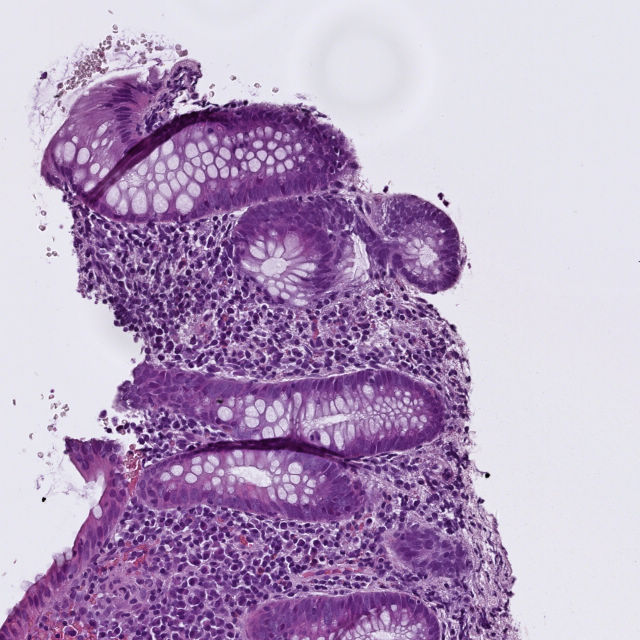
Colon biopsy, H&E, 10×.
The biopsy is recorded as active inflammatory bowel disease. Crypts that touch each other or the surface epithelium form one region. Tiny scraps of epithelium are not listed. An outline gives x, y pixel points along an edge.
Epithelium:
43,156 48,185 68,185 92,209 126,224 183,224 249,206 228,239 227,255 267,297 306,309 340,289 362,286 350,274 359,247 372,280 390,266 433,294 451,288 461,274 454,223 416,195 387,199 381,231 335,198 270,201 327,187 357,168 344,137 308,115 269,104 203,110 145,135 143,114 169,76 155,66 146,76 113,78 82,95
442,399 422,382 388,369 260,383 144,361 117,387 120,409 168,406 234,439 172,455 131,479 119,443 70,439 65,450 86,483 100,482 102,492 72,545 10,612 0,639 31,639 66,585 112,533 131,496 157,509 206,504 303,522 347,518 367,494 361,482 329,459 401,452 431,441 446,423; excluding 232,470 239,467 255,468 265,472 270,478 271,482 267,486 262,486 248,481 242,476 233,474
441,637 437,618 424,604 406,594 389,591 360,592 343,597 312,595 273,601 254,614 247,624 251,639
390,540 390,546 399,560 422,574 435,578 451,578 467,571 471,566 468,549 461,542 444,538 427,527 412,527 396,532
Epithelium makes up about 45% of the tissue, in 4 regions, 2 cut by the border.